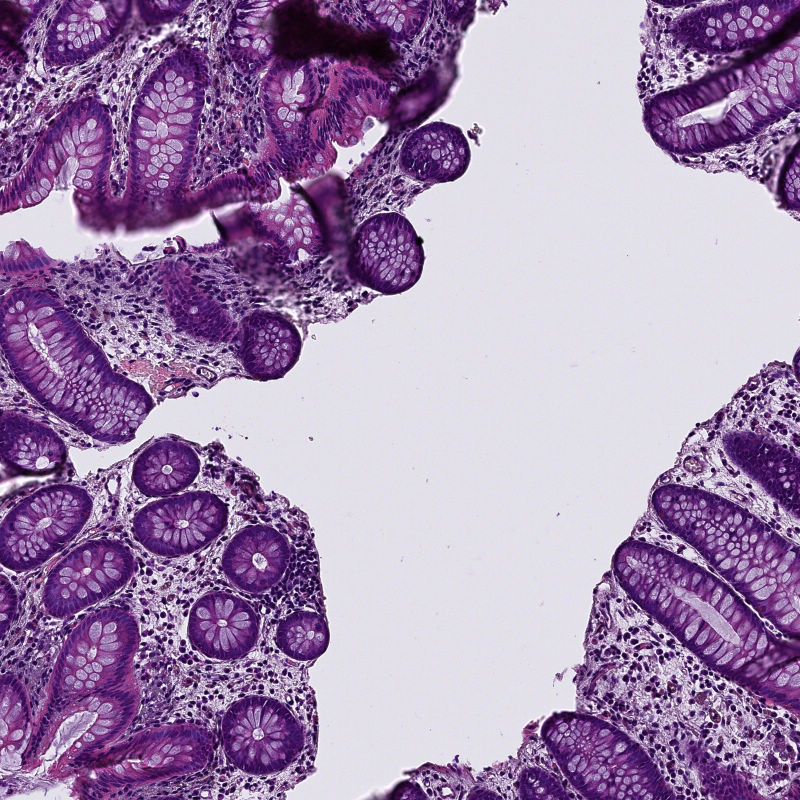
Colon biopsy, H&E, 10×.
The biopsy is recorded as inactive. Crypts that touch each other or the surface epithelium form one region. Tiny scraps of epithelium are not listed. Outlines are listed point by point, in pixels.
Epithelium:
(449, 81) (432, 71) (405, 80) (393, 71) (347, 66) (323, 99) (305, 55) (276, 53) (280, 16) (293, 0) (238, 0) (225, 34) (231, 58) (251, 76) (272, 63) (259, 93) (268, 143) (249, 167) (189, 192) (210, 80) (206, 58) (180, 49) (145, 81) (133, 106) (123, 198) (110, 191) (112, 120) (97, 99) (84, 97) (49, 124) (17, 176) (0, 180) (0, 214) (36, 206) (71, 179) (79, 219) (98, 233) (163, 229) (208, 212) (220, 236) (190, 252) (265, 243) (277, 263) (298, 275) (334, 248) (333, 209) (348, 196) (332, 171) (336, 147) (355, 145) (375, 120) (393, 129) (424, 120) (445, 101)
(52, 0) (0, 0) (0, 53) (22, 39)
(43, 55) (56, 67) (81, 64) (116, 40) (135, 9) (156, 26) (174, 21) (196, 0) (65, 0) (47, 31)
(358, 0) (358, 6) (369, 25) (385, 40) (396, 43) (410, 41) (421, 32) (433, 0)
(414, 132) (402, 146) (399, 158) (405, 173) (422, 182) (448, 183) (466, 172) (472, 153) (458, 128) (433, 122)
(441, 0) (442, 10) (447, 20) (462, 28) (468, 27) (471, 24) (475, 15) (477, 0)
(798, 0) (735, 0) (676, 22) (673, 34) (690, 49) (742, 54) (645, 105) (643, 120) (658, 146) (685, 157) (748, 143) (799, 109)
(0, 249) (0, 274) (5, 276) (25, 276) (54, 264) (53, 258) (44, 249) (34, 247) (26, 241) (15, 241) (3, 250)
(382, 213) (368, 219) (347, 241) (344, 268) (361, 284) (397, 295) (418, 282) (426, 256) (421, 239) (405, 217)
(799, 140) (780, 170) (776, 191) (782, 206) (795, 212) (799, 211)
(5, 297) (0, 347) (18, 382) (94, 439) (113, 445) (132, 440) (155, 405) (145, 389) (111, 366) (54, 293) (25, 287)
(163, 267) (160, 293) (179, 331) (203, 342) (234, 345) (246, 371) (263, 382) (284, 377) (296, 365) (303, 344) (285, 315) (260, 310) (238, 324) (195, 286) (183, 265)
(87, 491) (57, 483) (24, 498) (0, 527) (0, 563) (27, 572) (61, 551) (91, 515) (93, 502)
(0, 410) (0, 460) (9, 471) (26, 478) (41, 478) (65, 469) (69, 453) (57, 433) (27, 416)
(165, 439) (148, 447) (133, 467) (135, 485) (155, 499) (136, 515) (133, 533) (154, 554) (176, 558) (208, 547) (225, 530) (229, 510) (208, 491) (185, 492) (200, 462) (188, 445)
(659, 486) (656, 515) (720, 577) (628, 539) (611, 561) (617, 582) (708, 668) (799, 719) (799, 547) (719, 495)
(726, 436) (723, 446) (731, 461) (799, 521) (799, 457) (766, 434) (732, 432)
(130, 612) (106, 608) (71, 633) (37, 718) (23, 683) (13, 674) (0, 676) (0, 787) (9, 770) (4, 761) (15, 762) (24, 772) (37, 768) (61, 728) (77, 714) (80, 719) (70, 731) (80, 735) (57, 764) (58, 778) (72, 782) (75, 799) (112, 799) (119, 789) (191, 773) (206, 763) (213, 750) (211, 733) (196, 725) (147, 730) (109, 747) (136, 719) (140, 706) (134, 675) (140, 629)
(0, 575) (0, 643) (19, 614) (19, 598) (17, 592) (8, 580)
(129, 549) (113, 539) (90, 540) (64, 557) (47, 576) (42, 591) (48, 612) (62, 619) (124, 587) (135, 569)
(204, 595) (189, 614) (188, 637) (192, 644) (210, 658) (225, 662) (247, 655) (261, 630) (255, 610) (230, 593) (215, 591)
(268, 525) (255, 525) (242, 530) (225, 549) (222, 557) (224, 571) (242, 590) (258, 593) (268, 589) (286, 571) (291, 557) (289, 544) (282, 534)
(297, 610) (280, 623) (276, 642) (285, 654) (295, 660) (312, 661) (326, 651) (331, 633) (323, 616) (316, 612)
(234, 703) (224, 715) (221, 730) (229, 761) (256, 776) (286, 769) (305, 742) (299, 722) (286, 706) (270, 697) (248, 696)
(543, 725) (547, 749) (585, 798) (678, 799) (644, 749) (615, 725) (580, 711) (554, 714)
(686, 746) (689, 761) (714, 799) (799, 799) (799, 776) (780, 795) (763, 796) (736, 770) (721, 764) (699, 743) (690, 741)
(388, 795) (388, 799) (428, 799) (418, 785) (409, 781) (398, 784)
(519, 777) (518, 792) (521, 799) (572, 799) (560, 783) (541, 768) (524, 770)
Epithelium makes up about 55% of the tissue, in 28 regions, 19 cut by the border.